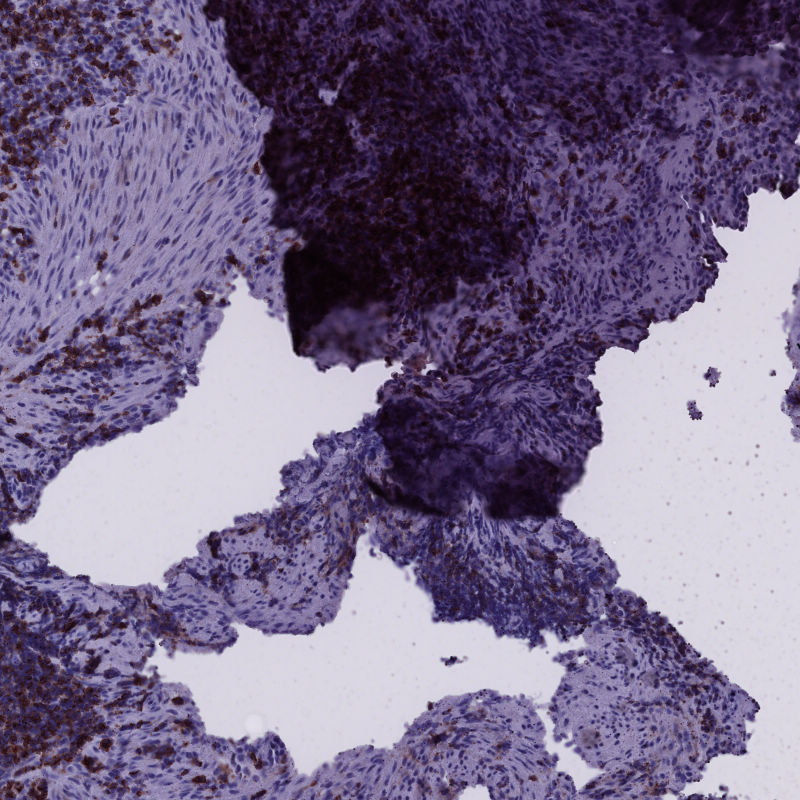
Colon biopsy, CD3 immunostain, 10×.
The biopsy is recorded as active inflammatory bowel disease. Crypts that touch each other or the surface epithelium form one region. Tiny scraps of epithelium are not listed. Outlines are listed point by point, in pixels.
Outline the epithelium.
There is no epithelium in this field.